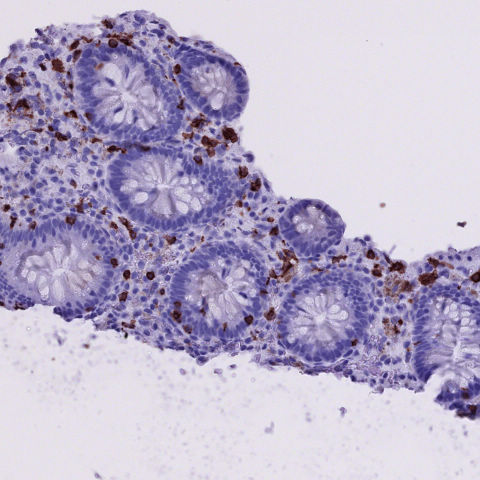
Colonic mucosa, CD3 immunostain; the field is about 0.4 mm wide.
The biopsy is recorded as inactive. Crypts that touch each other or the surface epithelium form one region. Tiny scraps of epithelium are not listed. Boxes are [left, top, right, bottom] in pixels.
Epithelium makes up about 45% of the tissue, in 7 regions, 2 cut by the border.
Epithelium:
[76, 40, 236, 232]
[178, 52, 249, 120]
[0, 177, 120, 320]
[169, 242, 269, 339]
[281, 199, 344, 256]
[275, 270, 372, 363]
[412, 284, 479, 406]